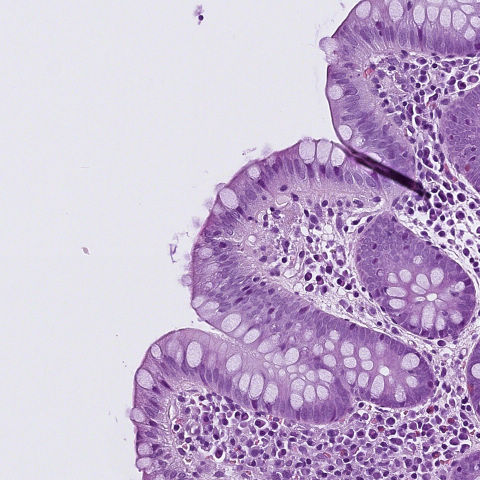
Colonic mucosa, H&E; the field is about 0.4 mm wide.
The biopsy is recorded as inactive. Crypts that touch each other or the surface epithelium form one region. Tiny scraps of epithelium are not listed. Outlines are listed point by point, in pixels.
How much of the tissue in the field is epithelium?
About 55%.
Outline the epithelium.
479,0 362,0 329,40 325,94 338,141 303,136 250,162 218,193 191,252 189,288 199,318 223,336 194,328 173,331 145,355 134,376 130,415 142,479 193,479 180,464 168,426 167,401 183,384 314,425 339,421 354,400 402,410 433,394 432,367 415,348 327,313 252,267 233,236 290,187 412,187 412,150 365,100 360,71 386,49 448,57 479,53
478,85 447,109 441,120 440,132 448,158 479,194
379,216 362,232 355,246 354,262 362,284 405,330 430,340 456,337 468,325 477,305 472,279 447,254 393,216
479,341 470,356 466,369 469,395 479,417
479,450 465,457 457,464 451,479 479,479